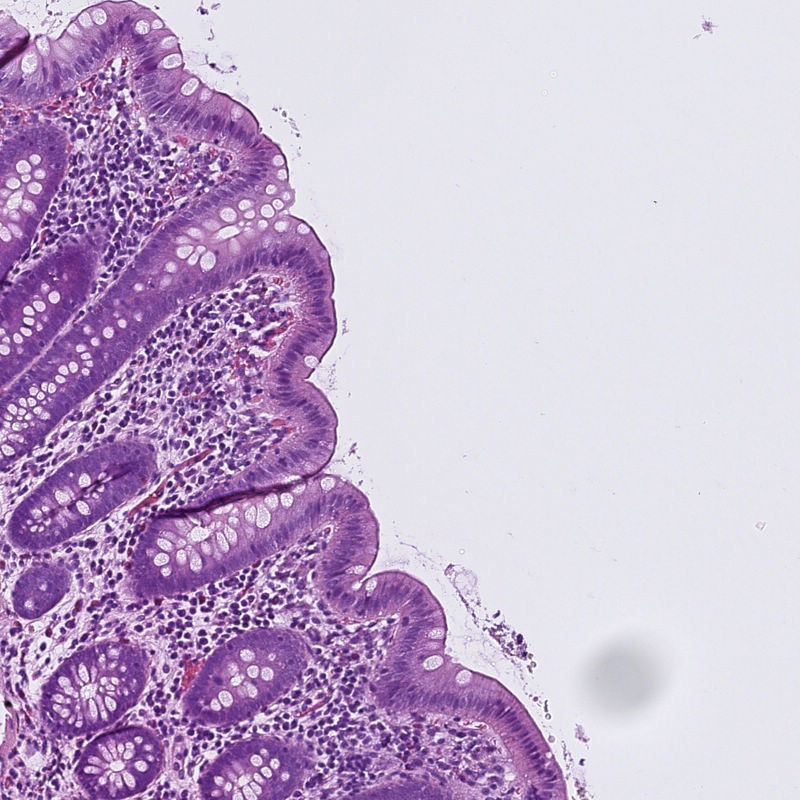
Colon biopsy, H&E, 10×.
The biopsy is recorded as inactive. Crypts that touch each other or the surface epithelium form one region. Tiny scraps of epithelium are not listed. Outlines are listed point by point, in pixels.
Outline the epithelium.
47,123 20,130 0,150 0,293 66,172 67,137
0,9 0,93 30,107 125,56 138,110 149,124 181,141 218,144 237,163 220,188 170,219 88,314 2,394 0,473 42,445 188,301 255,274 280,276 294,292 299,318 270,359 265,393 293,435 193,504 154,516 125,568 128,594 148,600 197,589 332,526 318,568 323,597 357,620 398,617 372,690 379,707 402,717 444,715 485,724 506,750 524,799 568,799 562,769 525,706 498,680 447,652 447,619 429,588 400,570 369,573 380,527 367,498 330,471 337,419 309,380 338,327 334,273 316,232 289,211 295,191 281,148 245,106 185,68 179,38 140,4 92,5 54,38 33,36
95,244 68,245 45,257 1,301 0,390 45,350 85,302 99,259
153,447 125,439 71,460 17,507 9,538 21,549 39,551 81,533 145,486 157,463
59,564 45,563 29,569 20,577 12,591 12,603 19,616 28,620 39,619 64,598 72,579
147,653 124,639 100,641 75,652 42,688 39,714 44,726 59,736 78,737 116,722 144,691 150,669
300,637 284,629 262,629 225,643 200,667 183,700 184,709 208,725 250,719 302,676 307,654
160,738 140,725 108,730 81,754 75,768 78,783 93,799 125,799 142,793 166,762
310,761 300,748 275,739 244,740 207,768 199,792 202,799 285,799 300,785
451,799 441,789 423,780 384,784 365,793 341,799
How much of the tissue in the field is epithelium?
About 50%.